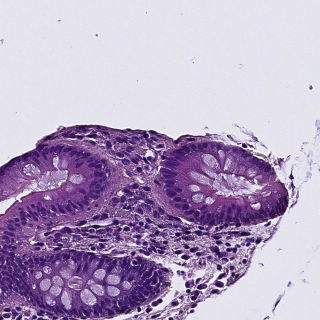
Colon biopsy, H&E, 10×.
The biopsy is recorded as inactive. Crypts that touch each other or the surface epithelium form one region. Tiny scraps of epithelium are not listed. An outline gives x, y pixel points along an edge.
Epithelium:
4,164 0,201 47,170 68,173 60,187 33,191 0,215 0,306 22,304 60,317 108,319 168,289 169,271 140,256 32,248 43,230 86,216 118,184 116,167 102,154 77,143 40,143
163,158 156,180 161,199 189,221 251,226 282,215 289,205 289,191 273,167 238,146 197,138
Epithelium makes up about 55% of the tissue, in 2 regions, 1 cut by the border.